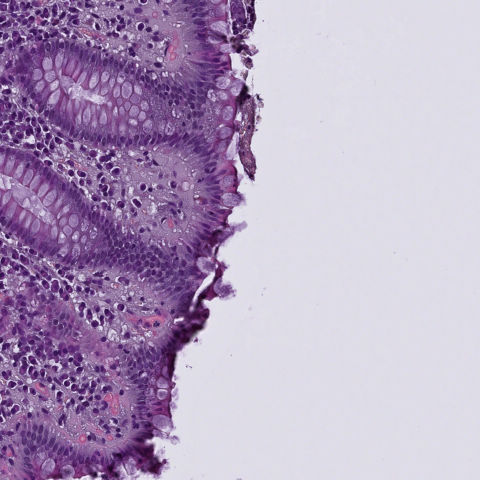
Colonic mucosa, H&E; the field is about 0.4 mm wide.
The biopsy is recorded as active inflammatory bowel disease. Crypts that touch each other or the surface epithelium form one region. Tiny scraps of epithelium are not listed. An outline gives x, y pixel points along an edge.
Epithelium makes up about 55% of the tissue, in 1 region, 1 cut by the border.
Epithelium:
(229, 0) (163, 0) (183, 46) (177, 68) (69, 39) (28, 47) (15, 64) (19, 89) (68, 137) (124, 156) (187, 163) (195, 206) (186, 235) (168, 238) (92, 202) (34, 154) (0, 145) (0, 226) (53, 261) (129, 280) (165, 318) (150, 336) (111, 340) (28, 281) (11, 300) (16, 315) (46, 339) (108, 364) (131, 432) (100, 447) (48, 418) (22, 417) (9, 433) (14, 464) (0, 479) (120, 479) (160, 470) (153, 440) (164, 438) (173, 419) (178, 355) (203, 327) (199, 291) (243, 198) (232, 144) (249, 90) (229, 51)